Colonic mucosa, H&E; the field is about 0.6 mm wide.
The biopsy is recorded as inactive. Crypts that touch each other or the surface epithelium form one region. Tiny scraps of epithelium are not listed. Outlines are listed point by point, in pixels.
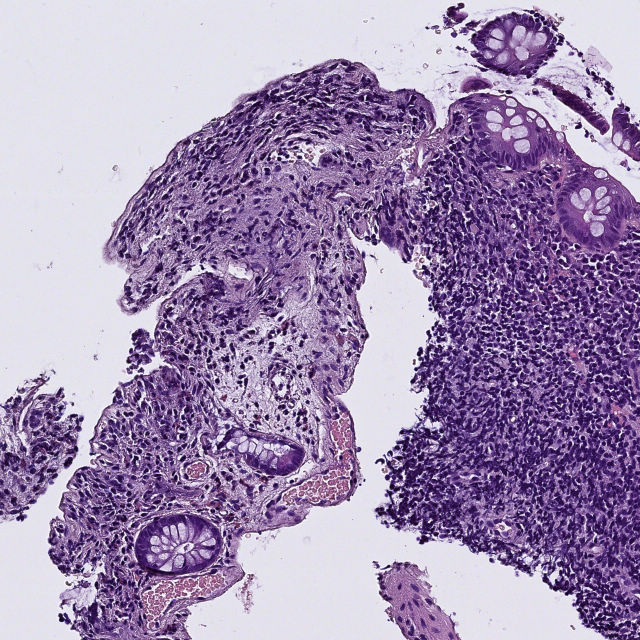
Epithelium makes up about 10% of the tissue, in 5 regions, 2 cut by the border.
Epithelium:
463,84 458,103 479,147 493,162 516,172 554,163 570,174 557,195 556,209 564,229 594,252 605,251 626,228 639,228 635,197 604,168 586,162 542,115 516,99 493,93 489,82 478,76
472,35 475,49 471,55 502,76 517,77 535,72 556,50 556,40 549,28 525,13 503,15
535,80 535,84 541,85 551,91 565,105 578,113 600,133 603,134 611,124 611,141 619,151 639,163 639,128 630,120 627,109 624,106 619,106 614,110 611,117 612,123 610,125 603,115 576,94 544,78 537,78
223,439 223,444 240,461 274,477 294,473 305,456 301,445 281,434 234,427
138,536 135,554 139,565 152,575 166,579 207,569 224,548 218,529 194,514 157,518